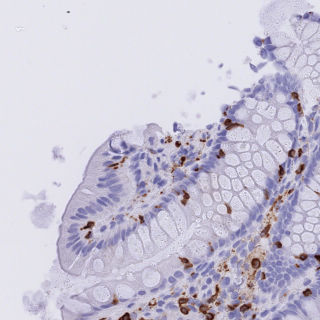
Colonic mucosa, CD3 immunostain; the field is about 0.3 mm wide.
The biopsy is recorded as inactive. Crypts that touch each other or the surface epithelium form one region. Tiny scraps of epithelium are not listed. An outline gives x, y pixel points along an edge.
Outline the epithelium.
319,13 294,12 288,22 291,36 280,30 279,22 269,24 253,44 275,72 264,75 226,109 203,161 148,210 106,235 98,235 96,226 127,197 129,164 146,152 146,146 132,130 123,129 93,152 61,215 55,253 57,266 68,278 94,282 63,294 58,301 60,319 108,319 118,308 174,289 199,265 249,234 295,161 304,131 306,81 311,85 308,93 319,102
319,138 279,210 254,276 259,293 265,297 286,296 319,264
319,274 309,286 269,319 319,319
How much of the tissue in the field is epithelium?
About 65%.